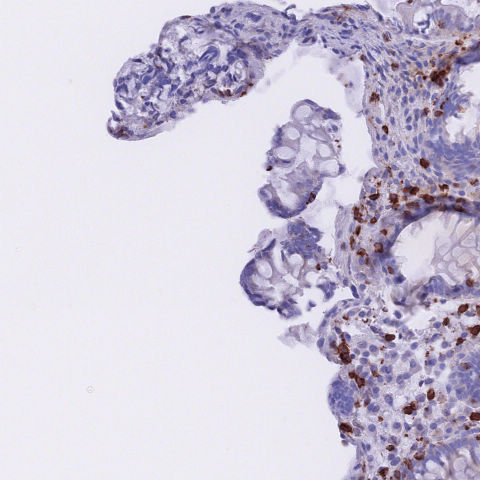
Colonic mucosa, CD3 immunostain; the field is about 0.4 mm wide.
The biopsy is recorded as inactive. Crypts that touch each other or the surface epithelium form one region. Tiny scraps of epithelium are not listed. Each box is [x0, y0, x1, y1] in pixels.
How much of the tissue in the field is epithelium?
About 30%.
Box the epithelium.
[259, 99, 342, 220]
[397, 0, 479, 180]
[239, 219, 338, 321]
[374, 200, 479, 308]
[327, 376, 359, 419]
[448, 348, 479, 408]
[389, 435, 479, 479]